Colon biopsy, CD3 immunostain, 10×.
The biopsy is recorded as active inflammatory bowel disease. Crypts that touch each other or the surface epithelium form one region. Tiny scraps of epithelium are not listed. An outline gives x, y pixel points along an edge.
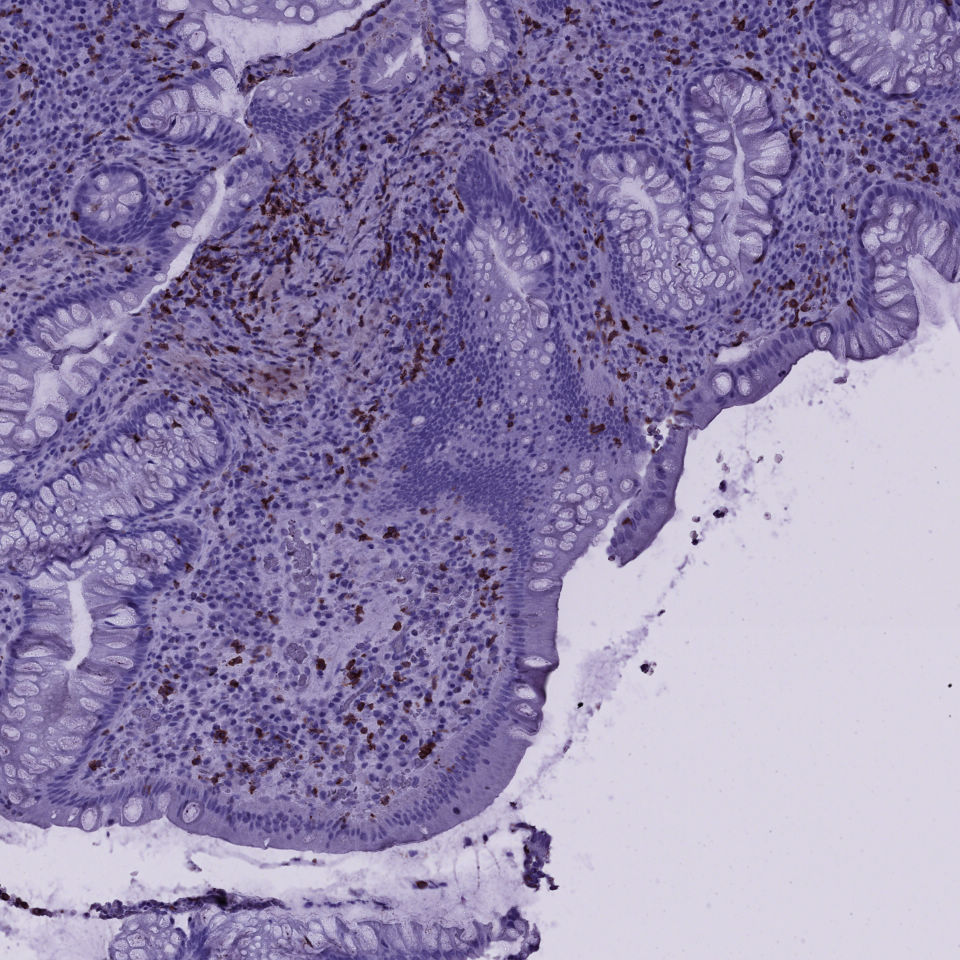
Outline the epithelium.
0,54 0,117 13,106 18,94 17,77
142,0 142,21 195,67 149,94 132,122 154,143 209,159 163,206 132,165 86,175 73,221 130,261 51,296 0,344 0,578 20,607 0,683 0,817 85,834 164,820 239,848 328,856 428,843 489,809 540,734 561,663 559,592 612,523 610,561 624,567 676,516 693,438 768,397 807,357 865,364 909,344 922,323 912,263 959,284 959,198 874,186 859,210 857,277 844,305 711,363 654,448 631,396 575,353 546,227 493,157 470,152 454,181 465,213 444,249 440,329 375,433 357,514 369,529 440,514 494,535 503,634 488,701 410,789 367,814 165,775 95,790 83,774 148,660 152,604 204,549 189,520 144,521 218,477 233,441 205,397 165,389 54,475 31,483 30,466 136,354 144,302 178,258 239,232 355,84 395,101 416,91 423,28 465,78 494,82 522,54 519,1 554,19 578,0 381,0 339,32 262,57 244,123 224,110 239,71 211,24 316,28 367,0
755,71 709,67 684,86 688,175 646,142 580,154 586,207 603,232 601,291 621,320 689,328 758,288 801,152
611,0 638,11 674,9 698,0
816,1 822,51 852,85 897,104 959,104 959,8 951,1
519,822 516,826 518,829 527,830 531,833 529,839 525,842 529,847 537,852 548,854 551,843 550,836 544,831 539,831 532,825
103,959 476,959 495,942 520,943 516,953 495,959 529,959 542,936 515,908 495,912 488,923 440,927 331,916 333,935 319,917 303,921 289,906 243,913 138,910 121,920
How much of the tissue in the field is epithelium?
About 50%.